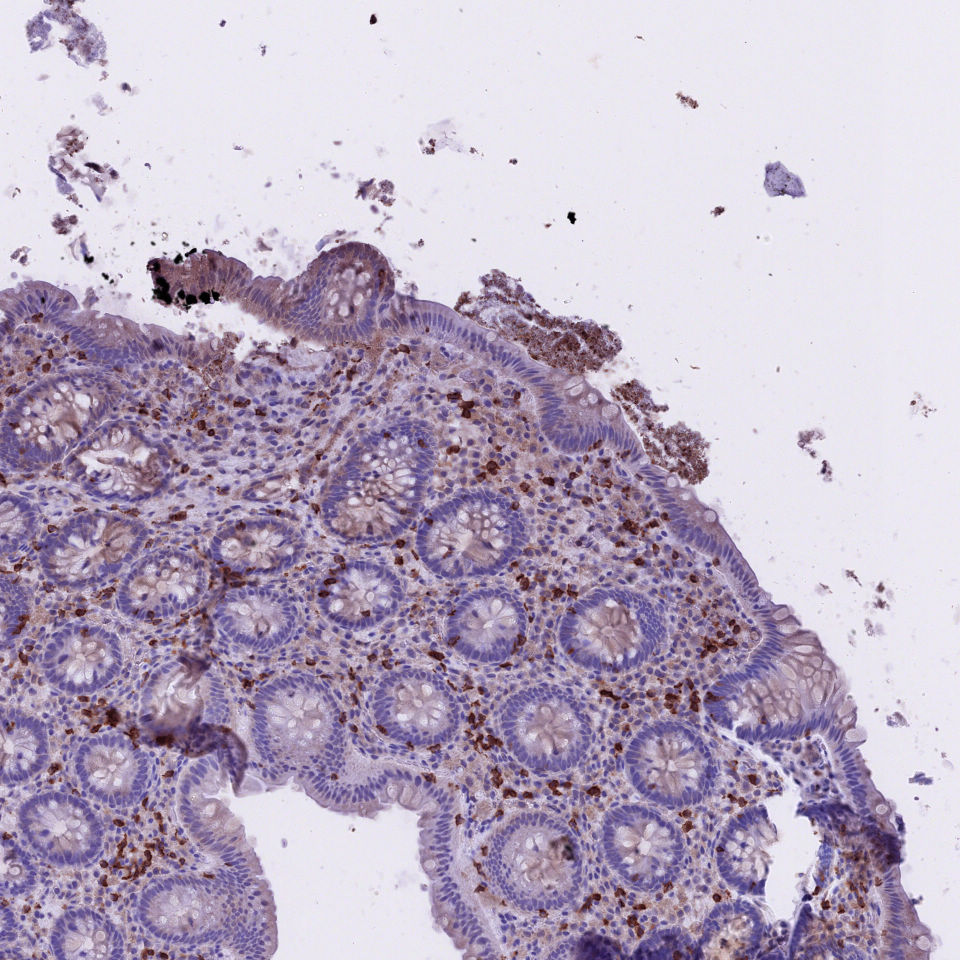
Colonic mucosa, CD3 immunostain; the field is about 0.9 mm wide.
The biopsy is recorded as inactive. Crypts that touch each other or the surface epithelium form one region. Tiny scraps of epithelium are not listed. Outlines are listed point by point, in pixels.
Epithelium:
(150, 262) (151, 296) (167, 309) (184, 309) (208, 299) (231, 301) (269, 327) (317, 346) (358, 345) (375, 338) (409, 336) (450, 345) (524, 386) (533, 395) (541, 427) (557, 450) (577, 454) (606, 449) (614, 453) (652, 492) (672, 534) (709, 559) (725, 576) (761, 629) (763, 641) (749, 659) (722, 675) (706, 693) (704, 706) (709, 718) (746, 742) (819, 736) (830, 750) (835, 777) (847, 796) (845, 803) (816, 804) (797, 814) (809, 821) (813, 834) (819, 837) (814, 872) (804, 877) (805, 903) (788, 956) (774, 951) (760, 959) (867, 959) (851, 945) (816, 937) (822, 922) (812, 903) (830, 884) (836, 850) (848, 842) (859, 844) (869, 854) (882, 901) (882, 944) (877, 959) (931, 959) (934, 938) (901, 882) (902, 841) (895, 823) (896, 807) (877, 789) (860, 750) (866, 733) (857, 723) (857, 708) (844, 676) (816, 633) (804, 628) (788, 606) (774, 602) (759, 584) (717, 512) (699, 499) (693, 487) (650, 461) (622, 412) (590, 384) (586, 375) (545, 365) (500, 330) (470, 322) (446, 305) (399, 292) (385, 256) (365, 243) (349, 242) (322, 251) (301, 276) (290, 280) (256, 275) (251, 263) (219, 249) (189, 251) (185, 256)
(0, 288) (0, 348) (20, 323) (29, 320) (55, 332) (77, 357) (97, 366) (65, 371) (19, 398) (1, 425) (1, 459) (15, 471) (37, 472) (76, 448) (68, 466) (72, 479) (88, 495) (129, 504) (159, 497) (171, 480) (172, 454) (164, 445) (124, 420) (110, 422) (92, 436) (89, 432) (127, 400) (111, 373) (123, 375) (146, 362) (164, 359) (213, 372) (221, 358) (215, 339) (101, 314) (69, 290) (45, 281)
(10, 493) (0, 494) (0, 561) (18, 551) (36, 533) (39, 524) (36, 506)
(144, 525) (102, 511) (73, 517) (45, 543) (43, 571) (64, 589) (98, 585) (137, 556) (148, 536)
(434, 425) (395, 418) (351, 447) (320, 492) (319, 518) (329, 534) (350, 544) (382, 544) (407, 530) (426, 506) (441, 448)
(533, 511) (489, 489) (460, 493) (424, 519) (417, 552) (432, 573) (448, 580) (494, 575) (530, 540)
(7, 569) (0, 569) (0, 652) (21, 636) (32, 614) (32, 593)
(65, 626) (53, 636) (41, 660) (46, 681) (71, 695) (102, 690) (122, 668) (124, 650) (119, 639) (92, 624)
(205, 563) (177, 549) (166, 549) (145, 558) (121, 579) (117, 592) (120, 611) (138, 623) (150, 625) (182, 615) (204, 593)
(247, 519) (218, 533) (211, 542) (211, 557) (228, 583) (213, 599) (212, 608) (219, 626) (236, 644) (250, 652) (267, 653) (289, 640) (299, 610) (287, 595) (267, 585) (238, 582) (252, 576) (273, 576) (292, 567) (305, 553) (307, 543) (296, 528) (283, 521)
(351, 561) (321, 582) (317, 601) (320, 612) (345, 629) (367, 631) (398, 613) (406, 598) (406, 587) (398, 574) (383, 563)
(514, 593) (503, 587) (470, 593) (448, 617) (447, 645) (465, 659) (498, 663) (515, 655) (526, 638) (527, 614)
(663, 612) (637, 591) (599, 590) (567, 609) (559, 642) (567, 655) (586, 669) (623, 673) (637, 668) (662, 647) (667, 638)
(1, 705) (0, 784) (19, 785) (43, 771) (48, 764) (49, 737) (42, 722) (34, 715)
(89, 739) (74, 757) (74, 769) (83, 787) (110, 807) (131, 807) (137, 803) (150, 779) (147, 754) (131, 739) (114, 733)
(143, 685) (139, 719) (162, 741) (199, 745) (198, 758) (180, 783) (178, 812) (214, 864) (212, 872) (160, 879) (142, 894) (138, 919) (166, 943) (217, 945) (233, 959) (272, 959) (277, 951) (273, 891) (243, 824) (216, 796) (229, 786) (245, 796) (293, 783) (320, 807) (372, 818) (394, 805) (415, 813) (431, 911) (462, 959) (503, 959) (489, 911) (552, 914) (571, 906) (582, 892) (584, 867) (576, 838) (544, 811) (512, 815) (463, 863) (461, 804) (453, 784) (360, 759) (341, 706) (308, 673) (278, 676) (256, 692) (245, 739) (238, 735) (229, 684) (202, 655) (181, 653)
(383, 676) (371, 697) (379, 732) (418, 750) (437, 748) (453, 739) (461, 727) (461, 708) (439, 676) (421, 667)
(521, 690) (508, 699) (500, 716) (508, 748) (538, 773) (575, 767) (594, 738) (594, 724) (582, 702) (552, 684)
(636, 735) (625, 752) (625, 769) (644, 798) (668, 809) (683, 809) (708, 801) (716, 792) (720, 764) (699, 734) (680, 723) (658, 721)
(0, 830) (0, 944) (9, 944) (17, 939) (21, 931) (12, 901) (35, 891) (40, 871) (30, 853) (10, 834)
(29, 799) (18, 812) (17, 825) (41, 859) (58, 868) (79, 868) (102, 850) (102, 821) (84, 800) (58, 791)
(608, 812) (600, 824) (601, 843) (608, 863) (623, 881) (640, 892) (674, 886) (686, 868) (685, 840) (678, 827) (638, 804)
(751, 807) (725, 825) (716, 847) (715, 862) (729, 886) (743, 894) (761, 896) (772, 863) (766, 849) (777, 841) (779, 832) (764, 808)
(50, 929) (56, 959) (125, 959) (125, 940) (120, 929) (106, 915) (89, 907) (66, 911)
(615, 958) (605, 941) (600, 936) (595, 934) (592, 936) (571, 938) (551, 949) (542, 959)
(769, 928) (754, 906) (731, 900) (711, 908) (692, 934) (678, 928) (653, 934) (633, 959) (753, 959)
Epithelium makes up about 50% of the tissue, in 26 regions, 10 cut by the border.